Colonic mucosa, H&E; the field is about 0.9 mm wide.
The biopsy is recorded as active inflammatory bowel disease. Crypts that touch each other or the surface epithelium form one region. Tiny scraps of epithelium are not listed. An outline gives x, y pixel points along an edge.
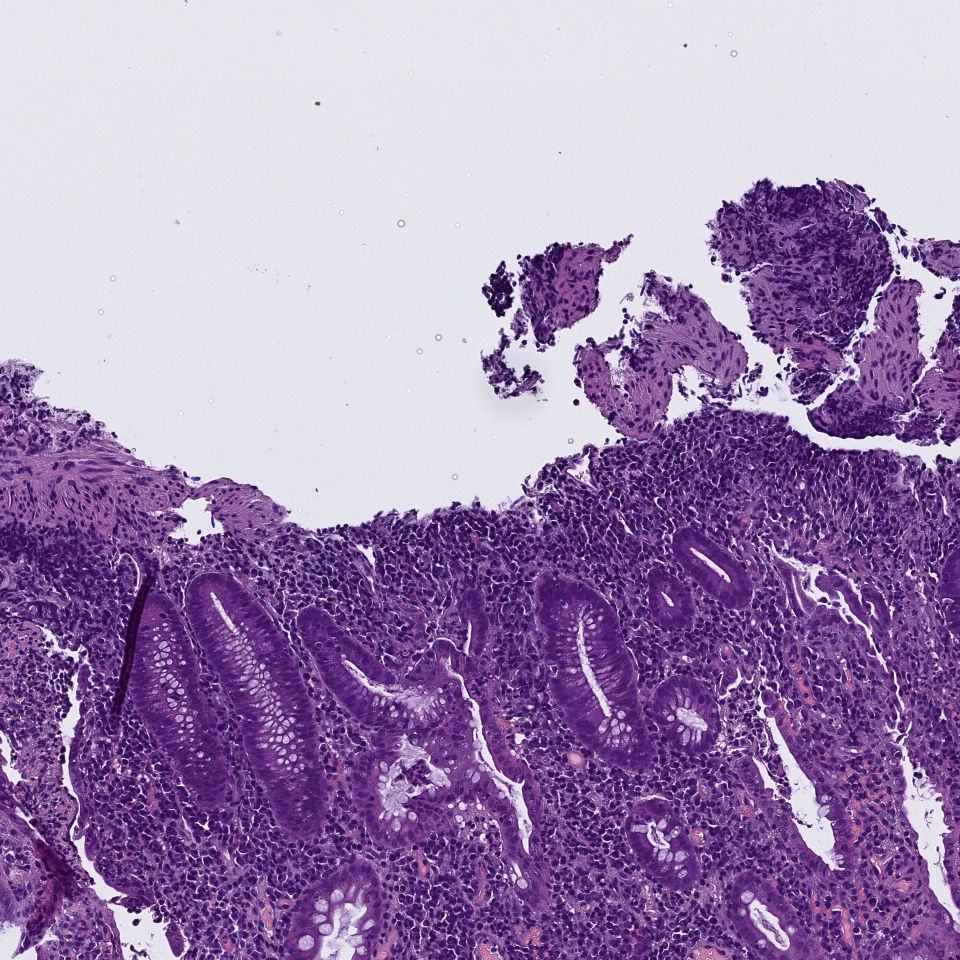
Epithelium:
149,593 129,616 133,700 198,802 213,807 224,800 229,779 216,724 199,692 199,668 182,619 167,597
206,573 186,597 193,631 241,716 244,744 276,818 292,835 308,837 321,829 330,790 306,688 261,605 229,575
305,610 300,635 324,681 372,730 371,748 352,770 352,792 374,839 405,847 432,833 455,836 489,816 503,837 502,873 523,911 536,911 548,895 537,836 543,802 477,677 491,628 480,593 468,591 457,605 469,653 437,640 406,675 388,670 322,611; excluding 407,742 421,748 431,765 443,774 439,781 402,804 406,810 404,816 388,818 380,794 381,778 401,758 402,745; excluding 478,718 481,722 480,727 482,736 494,766 507,779 521,786 522,797 528,812 529,820 532,825 527,847 524,846 520,824 515,808 507,798 502,799 500,797 500,791 489,773 486,771 485,765 478,759 478,745 476,742
548,575 540,583 536,599 545,635 545,683 559,713 600,757 635,772 644,771 652,762 655,747 641,716 636,679 620,639 618,620 592,589
654,570 648,580 648,600 652,616 659,625 670,630 688,626 695,612 690,593 670,573
679,532 674,537 672,549 686,572 711,596 732,608 744,606 753,592 745,568 693,529
776,558 774,564 785,584 789,606 802,625 811,632 826,628 843,628 859,641 869,663 884,680 888,689 888,710 878,724 877,731 882,739 887,767 892,776 895,813 905,831 905,839 912,856 916,860 918,883 929,905 929,911 924,927 911,941 903,946 879,945 871,952 872,959 959,959 959,925 950,912 938,901 929,886 930,876 927,861 920,854 918,848 919,835 907,817 908,810 903,804 907,798 905,794 907,783 903,767 900,764 901,749 895,744 901,738 908,755 911,758 918,758 933,785 932,787 936,792 942,794 935,799 942,803 942,820 947,826 947,831 940,834 944,845 944,855 941,860 944,863 947,882 953,891 952,904 957,910 959,920 957,830 950,817 941,785 924,755 914,744 914,718 901,689 890,636 892,623 882,596 869,583 865,583 861,587 860,593 857,594 849,582 832,569 826,573 820,573 814,582 815,586 833,599 837,599 840,595 843,596 852,614 843,618 838,610 818,605 805,595 799,575 804,575 805,572 797,571 790,564
959,548 947,560 939,585 943,612 949,627 959,639
0,737 0,805 15,828 31,843 32,846 43,854 65,888 71,891 74,888 74,881 68,870 64,867 55,852 36,834 35,830 19,814 19,803 13,783 9,780 3,768 7,761 2,753 3,751 0,746 2,741
83,665 79,669 76,679 78,684 76,698 81,701 79,717 75,723 74,737 68,752 68,774 80,804 78,825 74,828 73,837 78,839 82,835 85,836 85,853 93,863 94,869 106,884 125,895 124,897 118,896 120,906 129,911 152,906 157,897 146,884 115,872 98,854 97,840 91,829 91,805 85,789 80,784 80,752 86,737 86,714 91,702 86,693 91,672 87,665
673,677 654,696 654,720 673,748 690,755 707,752 723,728 718,706 697,681
727,645 723,646 718,653 718,659 723,670 722,681 718,688 718,692 721,695 724,695 738,676 746,681 750,681 756,673 756,669 752,665 744,662 737,653
764,690 760,698 765,713 775,721 787,747 813,786 819,815 829,822 833,837 831,854 835,866 832,868 805,843 792,822 788,807 765,785 764,778 752,759 742,758 737,763 737,773 772,826 784,835 794,852 809,868 832,884 848,880 857,864 859,846 846,807 830,781 819,771 795,738 791,717 777,694 770,689
0,881 0,933 5,925 13,924 17,917 17,907 6,886
372,866 365,862 353,863 326,877 306,892 295,907 294,921 285,940 283,959 316,959 324,935 321,927 331,925 337,911 348,917 347,906 363,913 355,924 356,935 361,940 355,947 352,959 372,959 380,943 389,907
639,803 630,812 625,831 641,865 668,887 678,891 690,888 697,880 700,866 680,816 657,799
742,874 726,899 726,915 737,936 764,959 819,959 815,940 772,884 752,873
172,919 167,926 165,936 168,940 171,951 175,956 179,957 184,950 185,943 182,937 179,922
Epithelium makes up about 25% of the tissue, in 18 regions, 6 cut by the border.